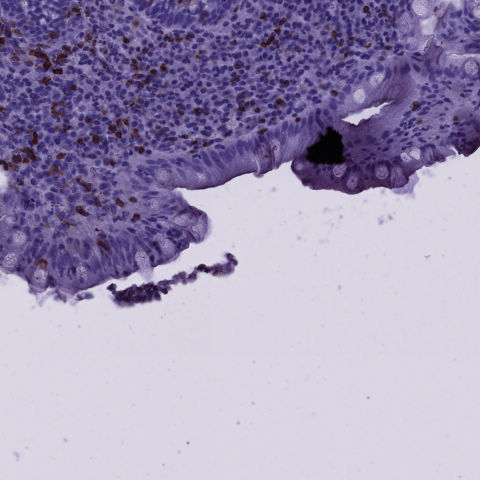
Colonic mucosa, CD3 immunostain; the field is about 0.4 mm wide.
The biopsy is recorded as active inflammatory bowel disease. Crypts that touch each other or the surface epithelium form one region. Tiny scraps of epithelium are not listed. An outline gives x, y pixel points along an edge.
Epithelium makes up about 40% of the tissue, in 3 regions, 3 cut by the border.
Epithelium:
(479, 0) (401, 0) (392, 17) (398, 59) (355, 70) (307, 115) (197, 153) (144, 155) (124, 173) (121, 190) (130, 208) (114, 228) (64, 240) (50, 232) (36, 204) (0, 193) (0, 266) (33, 288) (78, 292) (140, 269) (152, 272) (204, 241) (209, 220) (180, 190) (212, 188) (290, 164) (296, 179) (313, 191) (399, 193) (423, 168) (448, 156) (470, 157) (479, 148) (479, 107) (455, 109) (448, 136) (407, 142) (379, 158) (316, 164) (306, 153) (330, 128) (347, 147) (387, 138) (423, 81) (452, 91) (479, 87)
(0, 0) (2, 10) (18, 30) (37, 43) (56, 43) (67, 32) (72, 0)
(129, 0) (152, 20) (166, 27) (216, 25) (237, 9) (242, 1)